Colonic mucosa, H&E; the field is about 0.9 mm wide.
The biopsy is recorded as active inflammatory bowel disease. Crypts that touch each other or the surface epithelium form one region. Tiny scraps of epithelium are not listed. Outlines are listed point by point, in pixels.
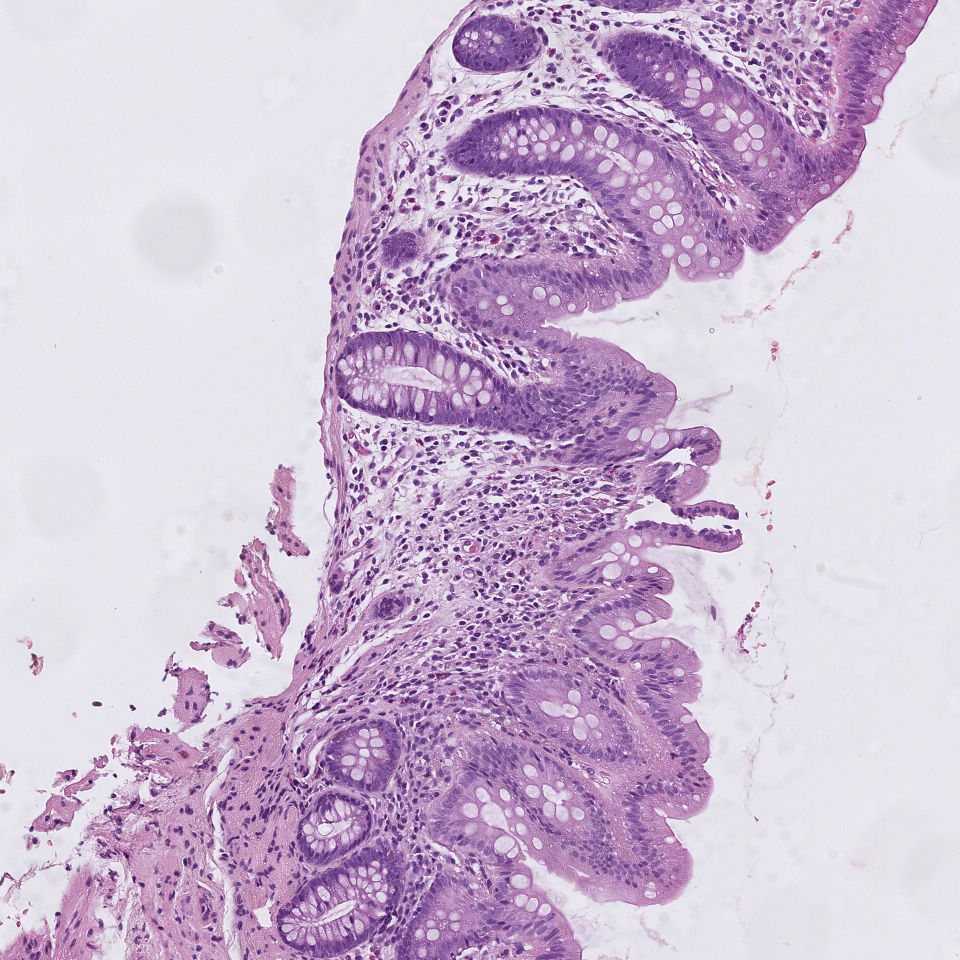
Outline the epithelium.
(939, 0) (868, 2) (838, 55) (834, 131) (824, 143) (811, 143) (742, 80) (678, 40) (625, 30) (602, 42) (599, 55) (612, 72) (682, 120) (735, 183) (741, 206) (732, 211) (666, 145) (617, 121) (537, 105) (475, 120) (446, 148) (458, 171) (571, 177) (625, 249) (586, 262) (484, 262) (452, 283) (449, 300) (460, 316) (548, 358) (549, 382) (516, 386) (428, 333) (397, 329) (348, 341) (333, 368) (339, 397) (385, 419) (542, 441) (628, 398) (631, 406) (537, 456) (566, 466) (638, 464) (639, 492) (676, 515) (736, 519) (730, 505) (689, 502) (707, 484) (722, 446) (709, 428) (666, 425) (678, 398) (674, 385) (616, 345) (552, 323) (646, 298) (671, 270) (692, 281) (727, 275) (743, 263) (746, 247) (761, 255) (855, 174) (865, 127); excluding (390, 371) (395, 367) (422, 368) (439, 379) (442, 388) (440, 390) (430, 390) (416, 385) (392, 383)
(452, 42) (452, 52) (457, 62) (483, 75) (496, 75) (521, 67) (534, 59) (540, 48) (539, 37) (532, 27) (522, 26) (499, 15) (472, 18) (457, 32)
(586, 0) (597, 6) (608, 6) (634, 14) (660, 14) (677, 8) (681, 0)
(424, 233) (417, 229) (403, 230) (390, 235) (381, 244) (381, 262) (384, 266) (396, 270) (415, 261) (426, 242)
(411, 597) (403, 589) (393, 592) (387, 591) (374, 604) (373, 615) (383, 622) (392, 621) (401, 615) (412, 603)
(739, 530) (641, 521) (554, 560) (554, 580) (598, 586) (603, 594) (569, 632) (584, 650) (624, 670) (630, 706) (660, 747) (659, 757) (649, 759) (640, 750) (633, 722) (604, 692) (543, 666) (515, 669) (505, 691) (520, 726) (628, 778) (608, 798) (531, 744) (494, 736) (469, 739) (455, 758) (451, 788) (430, 812) (427, 831) (441, 846) (479, 859) (491, 883) (485, 891) (461, 871) (440, 873) (406, 926) (395, 959) (452, 959) (511, 938) (530, 947) (527, 959) (582, 959) (570, 922) (535, 882) (528, 857) (591, 897) (643, 907) (664, 904) (683, 890) (692, 860) (667, 820) (689, 818) (708, 804) (714, 788) (704, 767) (710, 740) (686, 706) (700, 689) (697, 655) (677, 639) (634, 634) (672, 611) (663, 597) (672, 592) (673, 578) (646, 552) (665, 546) (729, 552) (742, 544); excluding (485, 805) (495, 804) (500, 808) (507, 824) (506, 829) (495, 824) (490, 825) (484, 819) (483, 808)
(385, 719) (354, 724) (330, 740) (324, 763) (337, 784) (366, 794) (387, 786) (401, 756) (402, 741) (395, 726)
(401, 852) (379, 842) (313, 878) (278, 911) (273, 922) (281, 941) (315, 959) (340, 956) (366, 942) (389, 921) (402, 896) (406, 863)
(366, 802) (329, 791) (304, 806) (296, 828) (296, 843) (305, 859) (324, 866) (368, 839) (374, 817)
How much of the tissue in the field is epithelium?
About 45%.